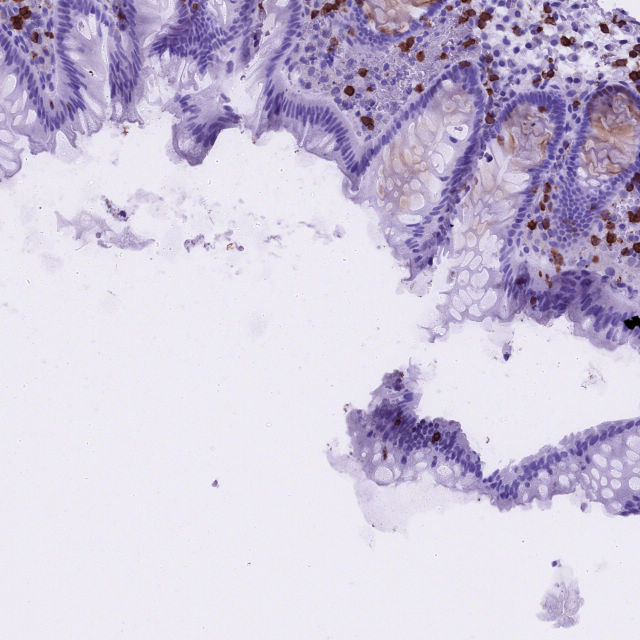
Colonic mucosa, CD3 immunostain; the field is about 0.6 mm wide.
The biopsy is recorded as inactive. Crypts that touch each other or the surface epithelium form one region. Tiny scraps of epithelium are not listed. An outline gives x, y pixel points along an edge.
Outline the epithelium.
0,27 0,182 22,168 21,137 31,154 55,154 58,132 76,147 107,123 142,127 138,108 161,79 172,95 153,104 174,120 179,160 199,165 227,129 286,131 337,166 347,199 376,212 408,272 405,283 433,274 442,256 453,259 445,279 452,286 438,305 452,318 449,327 469,320 513,335 507,329 515,321 564,317 595,348 628,345 639,355 639,308 592,270 540,268 519,255 564,133 558,96 515,93 486,124 478,72 464,61 362,143 333,105 300,94 284,75 283,59 303,28 300,0 117,0 115,20 93,0 57,0 52,95; excluding 251,69 252,80 249,90 253,92 259,87 260,91 255,99 254,112 251,118 245,121 243,116 230,105 230,99 222,84 224,81
355,39 364,49 383,51 416,33 447,0 356,0
628,87 599,89 584,108 545,228 556,255 568,256 592,238 639,170 639,95
347,412 350,450 338,463 344,470 353,465 353,475 378,487 417,484 427,472 434,488 461,494 464,501 487,498 500,511 529,508 534,501 549,507 554,496 572,495 582,512 596,502 609,516 639,515 639,417 566,435 485,477 485,463 458,421 419,416 420,371 413,364 386,373 366,409
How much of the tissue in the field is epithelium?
About 65%.